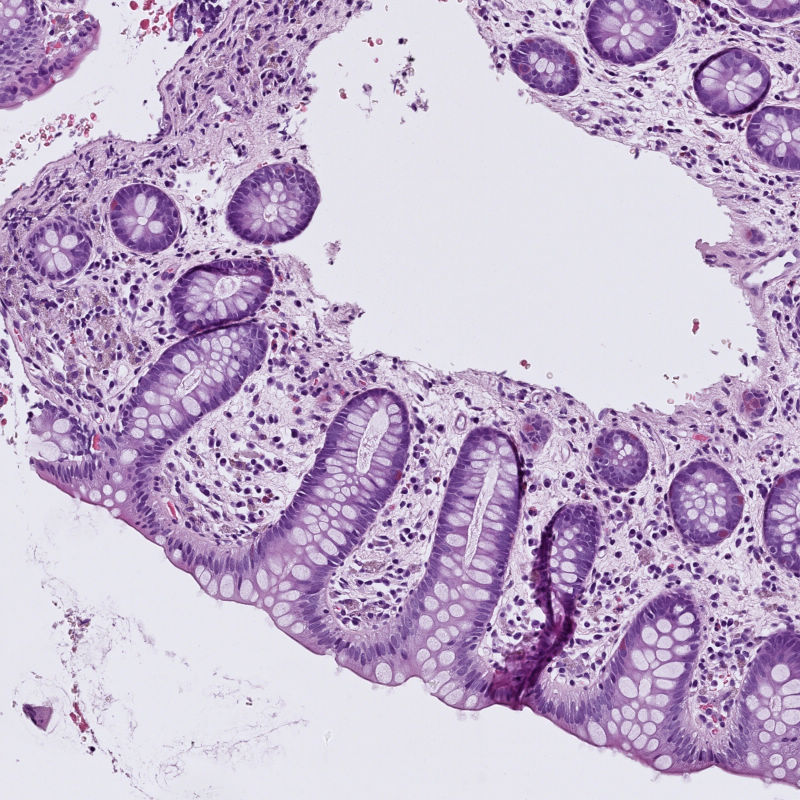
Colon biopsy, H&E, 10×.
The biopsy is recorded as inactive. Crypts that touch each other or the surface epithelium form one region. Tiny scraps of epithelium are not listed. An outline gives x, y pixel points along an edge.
Epithelium:
97,20 87,20 52,51 46,47 35,0 0,0 0,110 16,109 69,78 99,40
510,55 513,71 528,85 547,95 560,97 571,93 580,82 580,69 574,53 553,38 527,38
585,26 590,46 601,59 628,67 661,54 678,29 666,0 596,0
702,62 693,74 694,91 702,105 729,118 756,109 746,131 750,150 776,170 799,172 799,109 762,105 773,85 766,64 738,47 719,51
735,0 752,17 770,23 799,14 799,0
68,217 57,217 41,224 29,236 23,249 23,255 32,270 51,282 61,282 77,275 87,265 92,253 89,236
123,188 110,206 111,228 118,240 138,253 154,254 167,249 182,223 174,202 148,184
311,172 288,163 258,168 242,181 226,209 229,229 253,245 273,246 299,236 308,227 321,199 319,184
28,415 32,433 60,454 32,460 41,479 133,528 208,595 261,609 304,648 332,656 367,681 394,687 429,672 446,674 436,696 457,710 528,708 590,746 617,750 665,775 717,767 799,790 794,631 779,630 766,640 721,735 701,731 689,712 689,681 704,634 694,597 683,589 644,606 592,685 565,689 550,679 547,666 573,635 577,600 599,549 603,520 593,505 563,506 541,534 531,585 545,621 533,655 502,674 485,662 480,646 520,527 526,458 538,454 552,434 539,414 524,418 516,435 491,426 468,435 449,476 426,572 398,617 372,633 344,629 330,611 326,587 403,476 412,427 395,392 370,389 339,411 291,502 258,542 224,548 184,530 164,501 164,457 233,398 265,360 267,332 246,320 263,306 275,281 262,261 215,260 177,281 170,312 184,337 140,380 110,436 90,433 71,412 48,401; excluding 497,462 498,463 497,469 498,472 496,482 493,487 493,492 485,507 483,514 480,516 479,510 482,506 482,503 480,500 480,494 483,489 485,477 488,469 495,462; excluding 383,409 388,418 387,428 376,446 370,445 369,439 364,436 364,433 373,415 380,409; excluding 241,279 240,287 230,296 220,298 215,294 216,284 222,278 237,277
606,431 596,440 591,455 591,463 604,483 615,488 628,488 638,484 644,478 650,464 646,446 630,431 624,429
700,459 675,477 668,492 668,501 674,524 681,536 701,547 710,548 733,533 742,518 745,498 726,469 712,461
776,480 766,498 762,537 779,566 799,573 799,470
Epithelium makes up about 40% of the tissue, in 12 regions, 6 cut by the border.